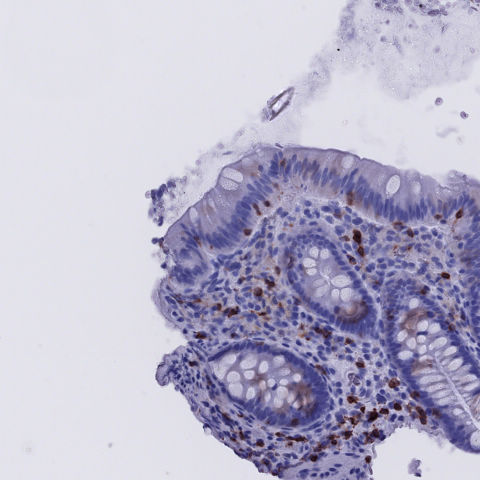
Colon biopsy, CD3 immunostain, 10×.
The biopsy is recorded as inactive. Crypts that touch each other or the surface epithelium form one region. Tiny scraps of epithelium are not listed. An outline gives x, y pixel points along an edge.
Epithelium:
(159, 245) (166, 282) (190, 287) (210, 272) (212, 254) (240, 244) (257, 220) (289, 194) (340, 199) (393, 225) (442, 224) (450, 228) (458, 248) (470, 328) (479, 345) (479, 181) (463, 173) (449, 174) (441, 183) (347, 150) (258, 143) (220, 170) (213, 186) (168, 228)
(293, 234) (280, 256) (292, 291) (308, 310) (340, 330) (370, 337) (376, 324) (372, 298) (336, 244) (312, 230)
(206, 361) (205, 379) (221, 400) (270, 427) (303, 427) (332, 409) (327, 386) (315, 368) (283, 348) (246, 340) (221, 348)
(386, 280) (380, 289) (386, 357) (449, 441) (479, 454) (479, 363) (418, 281)
Epithelium makes up about 40% of the tissue, in 4 regions, 2 cut by the border.